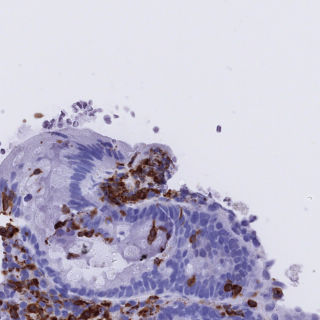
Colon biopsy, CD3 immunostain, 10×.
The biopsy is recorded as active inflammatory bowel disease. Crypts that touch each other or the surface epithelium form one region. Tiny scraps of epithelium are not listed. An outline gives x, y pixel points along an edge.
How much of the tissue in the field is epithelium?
About 60%.
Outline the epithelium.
0,167 0,213 28,223 33,258 63,291 86,298 176,293 219,300 238,295 256,277 252,253 218,214 162,203 130,209 97,203 91,184 140,153 136,145 95,132 46,134 15,148
151,319 248,319 244,316 227,313 214,306 180,301 167,306